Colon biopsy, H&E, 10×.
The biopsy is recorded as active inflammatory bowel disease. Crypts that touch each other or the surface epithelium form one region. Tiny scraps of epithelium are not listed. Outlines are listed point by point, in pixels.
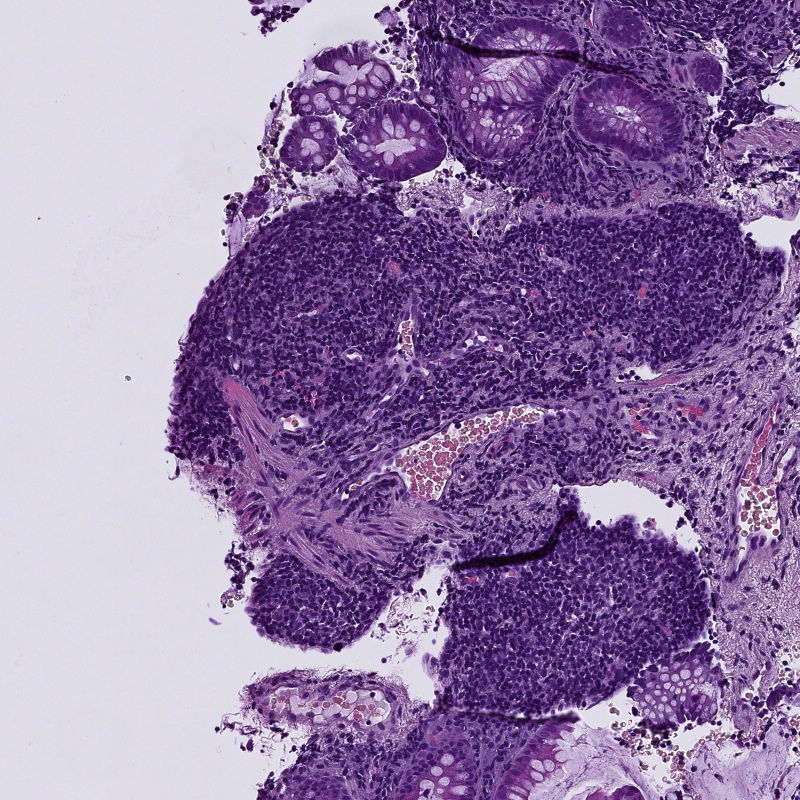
Epithelium:
310,61 311,82 290,95 297,120 280,150 290,168 313,174 332,162 338,118 352,126 341,142 349,160 375,177 403,182 441,163 446,145 432,118 411,104 384,101 395,84 386,62 357,45
564,29 532,18 506,18 444,56 441,93 469,151 506,161 537,138 548,99 580,58 577,40
574,102 574,124 587,140 637,161 660,162 683,144 679,110 630,78 603,77
602,14 600,28 610,42 629,48 639,44 645,36 645,26 629,10 611,7
696,57 689,67 692,79 709,93 714,92 720,87 723,78 723,70 720,63 709,55
466,743 447,734 427,740 408,763 394,799 474,799 477,771
574,715 555,716 546,723 508,770 494,799 531,799 536,788 565,763 561,758 562,744 574,733 578,720
708,643 658,659 629,687 627,695 646,728 672,731 683,723 701,725 717,716 729,680
799,680 792,684 781,684 775,687 767,696 767,705 770,708 773,708 778,704 785,702 799,707
292,799 352,799 345,785 337,777 322,772 314,772 306,777
637,788 631,785 626,785 612,792 607,790 598,790 589,794 585,799 644,799
Epithelium makes up about 10% of the tissue, in 11 regions, 5 cut by the border.